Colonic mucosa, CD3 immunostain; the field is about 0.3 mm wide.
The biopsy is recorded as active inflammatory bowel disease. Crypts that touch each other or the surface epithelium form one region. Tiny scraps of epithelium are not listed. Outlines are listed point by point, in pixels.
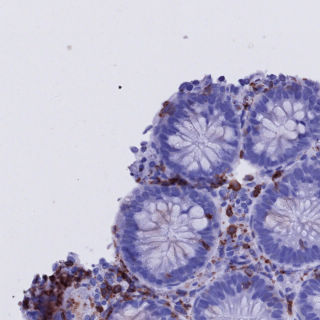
Epithelium:
319,90 300,82 268,89 249,114 242,135 236,112 222,94 180,97 160,116 160,155 176,174 200,184 229,173 240,157 258,167 288,163 319,139
194,187 168,182 148,185 120,209 117,224 122,253 130,268 153,285 172,285 192,277 215,244 220,214 212,199
313,164 295,168 272,185 252,218 266,254 290,266 319,261 319,167
108,319 179,319 168,310 142,299 124,302 111,312
193,309 194,319 286,319 275,288 249,272 219,278 200,294
319,273 302,288 298,296 298,309 304,319 319,319
Epithelium makes up about 60% of the tissue, in 6 regions, 5 cut by the border.